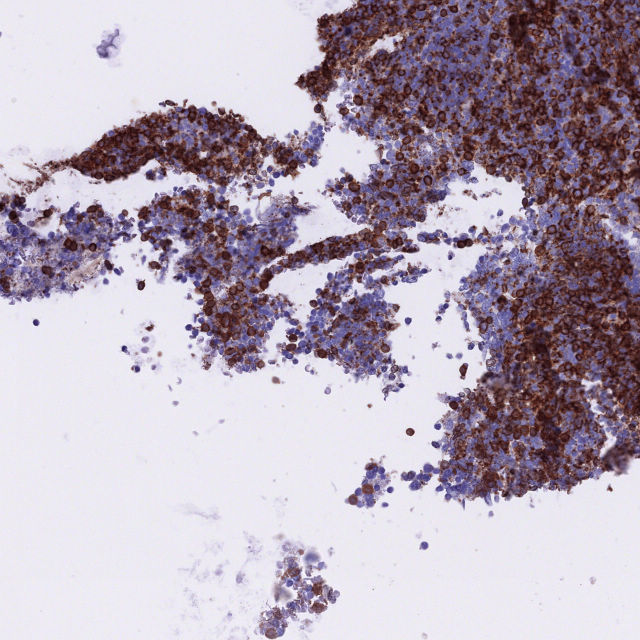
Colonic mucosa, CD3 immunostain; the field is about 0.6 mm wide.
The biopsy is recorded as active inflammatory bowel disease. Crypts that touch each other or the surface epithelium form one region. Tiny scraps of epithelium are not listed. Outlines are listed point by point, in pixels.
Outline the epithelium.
There is no epithelium in this field.